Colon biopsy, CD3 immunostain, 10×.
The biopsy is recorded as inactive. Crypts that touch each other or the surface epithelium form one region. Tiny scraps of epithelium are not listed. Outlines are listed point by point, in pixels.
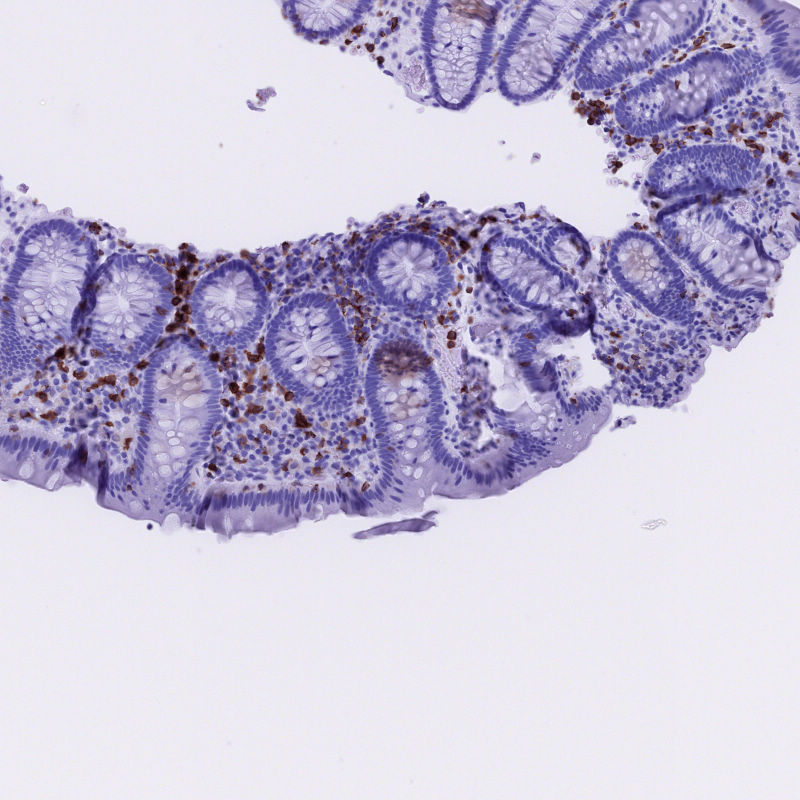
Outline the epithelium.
283,13 306,40 329,42 352,31 378,0 285,0
512,0 430,0 420,24 420,49 439,105 460,111 479,95 501,11
616,0 531,0 498,55 501,93 527,104 554,89 571,56
714,0 636,0 585,48 577,84 604,90 648,69 695,33
799,8 783,0 727,0 755,27 761,44 731,53 701,52 626,92 614,111 624,139 643,141 695,122 772,74 789,91 799,133
0,299 0,374 11,382 46,369 80,333 105,375 147,360 128,464 115,466 95,442 0,421 0,480 47,492 87,484 105,510 160,527 172,518 179,527 209,529 224,539 270,536 338,514 417,513 432,497 502,496 575,459 622,400 610,385 567,391 547,355 552,346 586,334 598,315 576,278 590,266 591,243 564,222 547,233 541,250 505,232 480,248 485,282 537,316 509,331 514,378 530,397 514,410 490,409 498,449 468,459 450,446 445,382 421,338 395,331 376,345 362,386 378,460 376,474 362,482 264,489 200,483 222,419 223,378 200,339 165,332 177,306 175,278 165,264 142,253 115,253 103,261 92,237 63,217 51,217 20,238
379,242 363,262 379,299 412,314 435,313 457,292 455,258 449,250 413,231 397,232
621,233 612,241 607,261 616,282 654,315 682,326 692,322 696,302 690,283 668,251 648,233
659,157 646,187 658,200 679,197 654,223 671,249 713,291 730,299 766,300 781,266 754,231 722,209 720,198 768,176 770,162 761,152 730,144 695,145
799,204 796,206 794,210 780,225 781,230 785,233 791,235 798,244 799,244
242,259 214,268 190,296 197,331 218,348 248,348 255,343 269,306 262,280
306,292 282,308 268,327 265,356 270,371 289,400 325,412 349,411 360,388 359,357 351,332 331,296
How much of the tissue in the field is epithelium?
About 60%.